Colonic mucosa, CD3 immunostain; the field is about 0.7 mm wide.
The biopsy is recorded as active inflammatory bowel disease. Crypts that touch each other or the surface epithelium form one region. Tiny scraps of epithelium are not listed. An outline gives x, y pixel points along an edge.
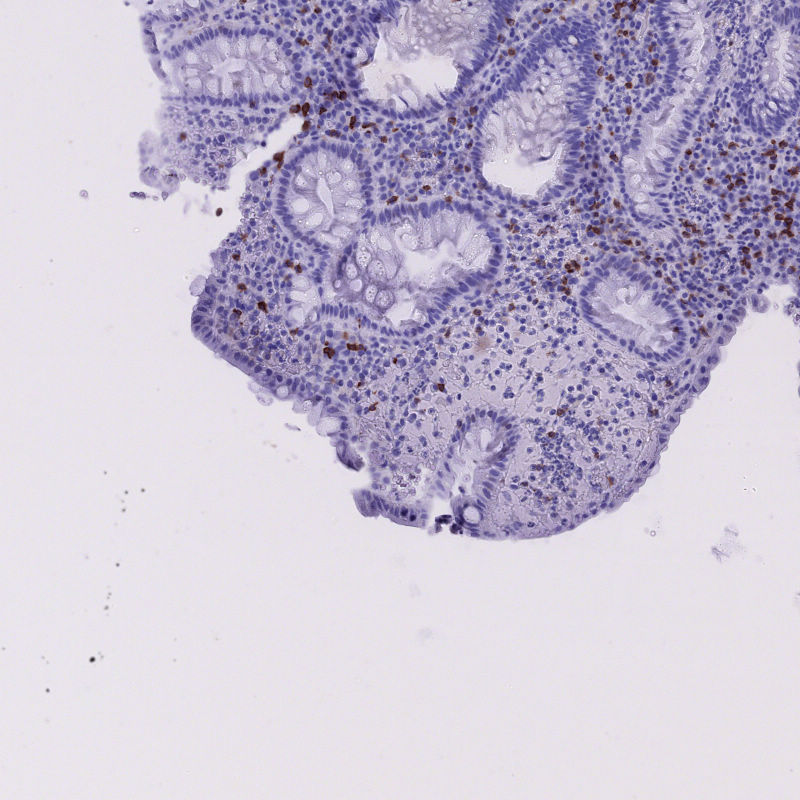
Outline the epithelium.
139,18 165,104 255,110 286,104 305,85 304,59 277,32 224,23 187,29 233,0 158,0
351,94 396,120 452,109 527,0 380,0 360,14 344,53; excluding 364,71 376,61 376,49 382,40 395,50 402,61 414,60 423,51 433,56 449,56 456,71 456,81 452,87 423,91 402,73 387,82 381,92 374,92 366,84
585,16 536,36 482,105 469,159 494,198 535,210 561,198 582,173 583,134 601,82 598,35; excluding 484,166 492,159 496,150 509,153 512,149 516,149 519,153 519,161 523,165 550,162 554,167 551,178 534,194 528,194 491,181 484,174
723,0 655,2 653,22 665,50 665,71 614,161 622,199 645,228 664,223 676,165 723,73 726,49 717,27
799,4 771,15 742,46 731,98 745,128 758,136 777,135 799,110
218,248 210,256 212,269 191,313 191,332 219,359 247,376 260,393 279,402 290,402 295,413 304,414 316,432 329,439 332,447 336,448 338,461 349,470 359,472 365,464 354,447 359,437 358,421 334,399 330,390 310,379 290,376 267,367 232,344 219,331 214,312 227,280 230,253 226,248
279,172 275,211 315,258 282,285 292,328 334,321 414,339 499,273 504,241 485,213 451,198 378,208 370,163 347,144 309,144; excluding 463,260 460,263 452,261 443,262 430,280 425,280 420,276 411,276 406,265 409,252 425,254 431,251 438,251 443,245 447,245 451,251
609,256 579,292 583,317 622,351 646,362 675,364 687,351 688,330 673,299 630,257
764,294 758,291 749,291 734,302 723,326 714,335 709,351 700,354 692,383 668,410 656,432 656,439 643,458 639,472 632,483 609,502 606,509 607,514 612,514 627,502 645,484 649,477 657,472 660,466 661,453 668,448 670,436 679,425 681,416 709,385 711,371 721,360 722,353 720,347 725,345 736,332 736,327 747,314 746,309 748,307 754,312 760,313 768,309 770,300
522,420 502,406 482,403 472,407 456,422 421,498 363,489 354,494 359,512 364,517 426,530 429,535 440,532 444,524 454,535 467,532 479,540 511,538 513,527 498,522 496,512 525,432; excluding 469,466 473,470 473,482 468,491 463,491 461,495 453,502 450,514 441,514 436,516 432,525 430,522 434,510 434,501 446,500 450,496 457,482 460,469 464,466
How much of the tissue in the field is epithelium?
About 45%.